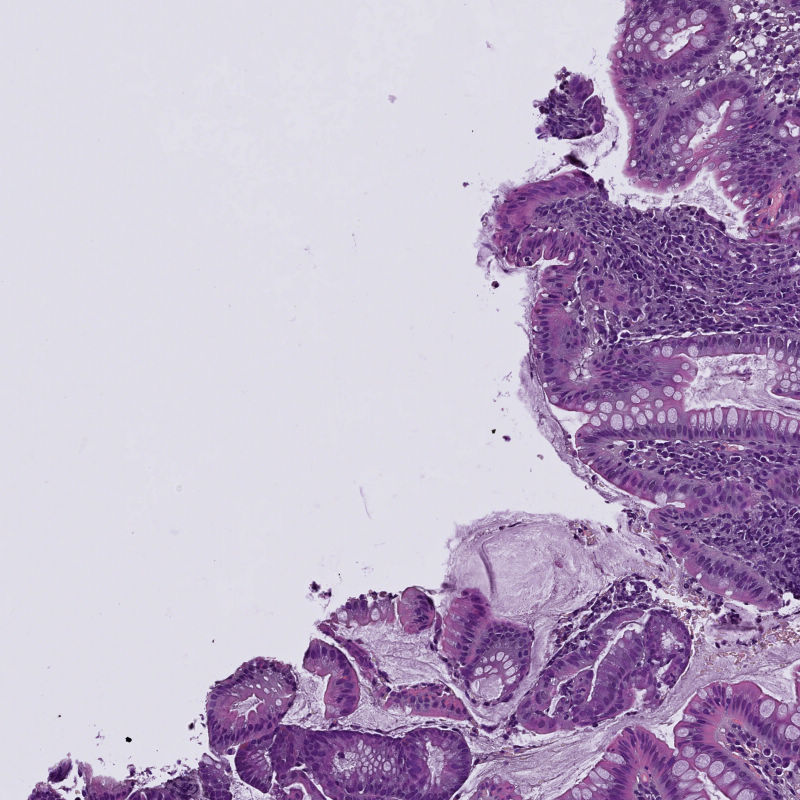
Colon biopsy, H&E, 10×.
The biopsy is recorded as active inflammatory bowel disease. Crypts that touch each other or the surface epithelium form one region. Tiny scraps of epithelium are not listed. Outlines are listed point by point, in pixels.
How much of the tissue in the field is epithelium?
About 50%.
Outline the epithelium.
564,79 560,84 560,89 588,115 592,125 591,132 597,136 606,122 605,110 600,98 595,94 591,82 579,76 574,76 570,80
630,0 610,54 629,133 623,173 637,188 666,194 710,172 743,214 747,243 799,250 799,109 768,107 736,76 667,106 652,93 725,45 730,0
512,188 496,209 497,251 520,268 546,263 529,316 530,366 551,404 584,417 575,437 581,460 652,506 655,541 692,581 739,603 773,610 777,599 763,578 686,530 687,523 753,507 756,493 734,481 686,481 628,465 614,443 654,439 799,447 799,337 742,331 670,337 590,354 591,331 575,293 585,244 576,234 558,230 527,236 526,227 537,205 583,194 595,182 576,169; excluding 688,390 701,360 764,358 774,371 773,394 789,398 795,404 780,409 747,409 735,405 696,408 688,404
766,477 764,486 771,499 778,502 799,503 799,468 780,468
426,590 414,586 398,598 354,598 318,626 336,643 312,641 302,667 326,683 325,729 282,724 297,701 299,685 291,666 257,657 219,682 206,704 213,755 199,765 204,799 232,799 226,754 235,755 245,783 273,799 451,799 472,769 461,734 425,726 395,737 339,727 358,707 360,677 388,709 410,708 411,716 467,718 468,708 447,685 395,690 368,651 337,635 340,628 393,623 411,637 425,635 437,617
465,583 444,615 441,661 476,708 493,710 509,703 526,680 536,637 524,624 497,619 484,593
689,629 665,610 613,612 586,644 541,674 518,708 520,720 538,734 567,733 619,715 642,691 643,706 655,711 665,701 662,688 674,685 689,665
78,770 78,775 83,781 81,795 84,799 179,799 166,787 137,790 130,782 95,775 88,767
799,665 791,674 793,703 751,681 712,682 688,703 672,744 642,726 628,727 580,782 550,799 634,799 639,772 649,772 666,799 773,799 719,743 719,727 742,723 778,753 799,760
469,799 523,799 514,784 500,776 493,776 483,780